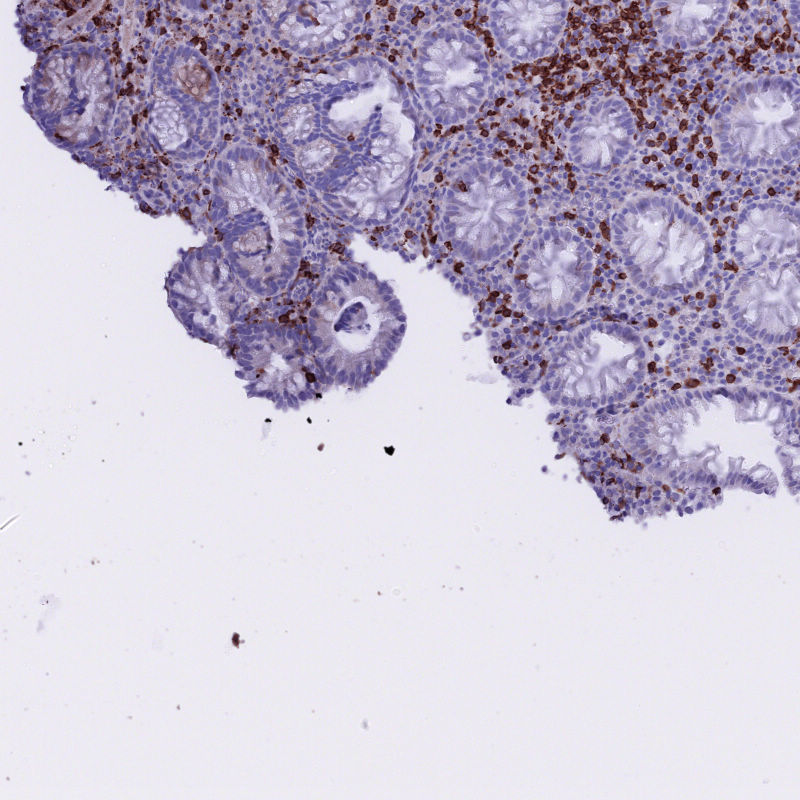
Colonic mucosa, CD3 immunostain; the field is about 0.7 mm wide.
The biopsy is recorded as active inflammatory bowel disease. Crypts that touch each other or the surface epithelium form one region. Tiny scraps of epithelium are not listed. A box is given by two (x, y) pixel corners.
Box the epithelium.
(31, 42)-(117, 152)
(146, 44)-(220, 161)
(257, 0)-(372, 56)
(272, 55)-(421, 227)
(416, 28)-(489, 125)
(489, 0)-(568, 61)
(566, 97)-(636, 173)
(654, 0)-(729, 51)
(714, 77)-(799, 167)
(783, 0)-(799, 43)
(166, 147)-(407, 412)
(442, 161)-(528, 263)
(513, 229)-(593, 318)
(612, 196)-(717, 299)
(726, 201)-(799, 345)
(541, 322)-(648, 409)
(623, 387)-(799, 495)
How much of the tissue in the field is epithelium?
About 50%.